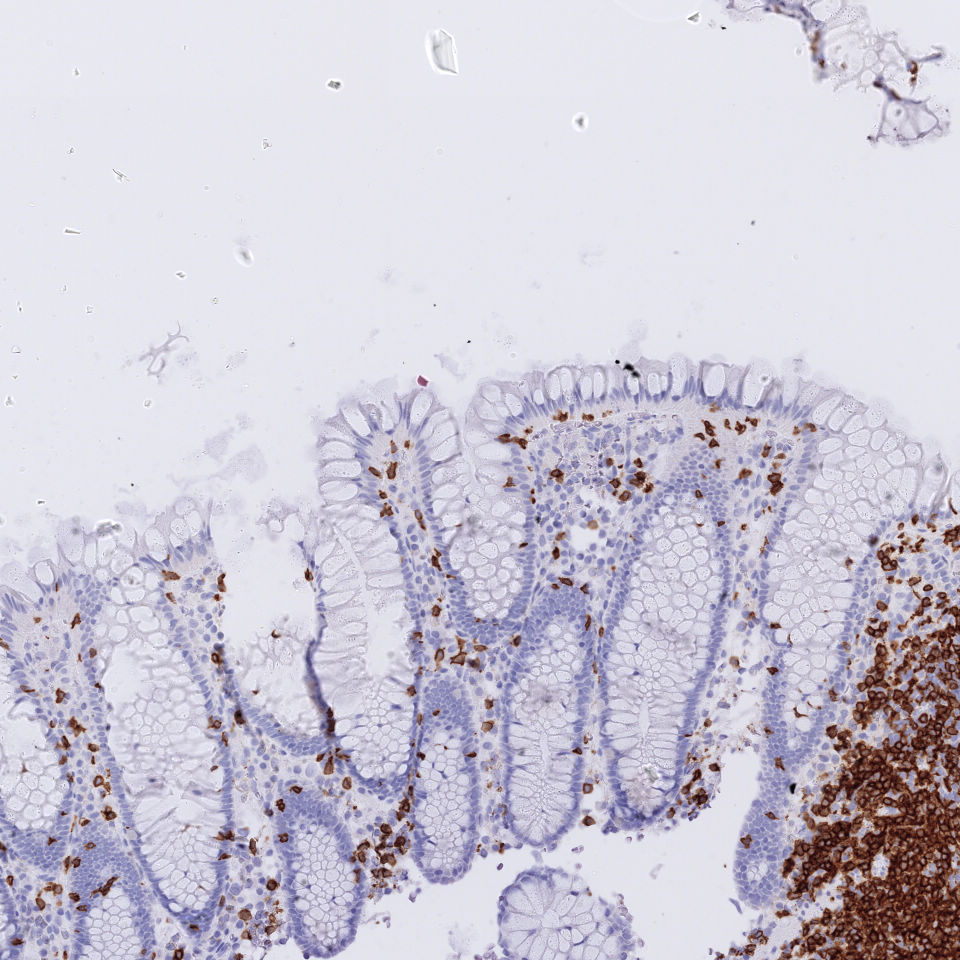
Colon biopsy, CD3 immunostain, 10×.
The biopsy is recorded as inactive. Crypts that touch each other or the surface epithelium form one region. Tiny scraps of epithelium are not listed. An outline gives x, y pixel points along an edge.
Epithelium makes up about 60% of the tissue, in 5 regions, 5 cut by the border.
Epithelium:
(959, 468) (949, 477) (941, 453) (927, 459) (882, 408) (871, 427) (870, 406) (840, 386) (772, 376) (747, 404) (750, 364) (725, 363) (714, 396) (707, 359) (535, 368) (485, 381) (462, 416) (427, 383) (391, 406) (376, 384) (374, 403) (351, 393) (320, 424) (322, 502) (306, 518) (288, 506) (315, 593) (302, 656) (311, 708) (289, 722) (269, 683) (246, 688) (254, 664) (230, 655) (229, 640) (224, 672) (254, 730) (296, 759) (334, 756) (360, 786) (402, 800) (410, 857) (429, 884) (472, 869) (484, 825) (476, 708) (452, 676) (422, 692) (427, 612) (379, 466) (382, 445) (398, 442) (455, 627) (480, 646) (514, 637) (497, 707) (504, 829) (546, 850) (575, 828) (597, 702) (607, 813) (640, 832) (681, 791) (729, 634) (744, 439) (754, 427) (788, 433) (797, 455) (754, 575) (770, 650) (758, 794) (732, 866) (739, 900) (765, 910) (785, 886) (793, 797) (848, 688) (883, 541) (958, 520); excluding (340, 535) (350, 542) (351, 550) (362, 569) (362, 574) (365, 576) (365, 589) (371, 591) (374, 596) (380, 596) (378, 601) (373, 603) (374, 609) (379, 611) (388, 603) (402, 601) (403, 613) (396, 623) (400, 629) (410, 624) (412, 625) (406, 631) (405, 647) (408, 663) (406, 664) (403, 659) (398, 658) (394, 662) (396, 667) (391, 668) (382, 676) (376, 674) (370, 675) (365, 669) (366, 660) (362, 657) (367, 652) (367, 644) (371, 640) (367, 632) (368, 622) (365, 619) (367, 615) (359, 617) (356, 613) (351, 615) (346, 612) (347, 609) (365, 607) (364, 602) (360, 602) (356, 598) (361, 593) (360, 585) (351, 586) (349, 584) (352, 580) (359, 577) (359, 571) (355, 569) (353, 560) (349, 558) (330, 575) (323, 571) (323, 565) (328, 559) (339, 556) (344, 559) (347, 556) (346, 551) (342, 553) (338, 552) (344, 548) (339, 540); excluding (912, 468) (916, 472) (915, 488) (910, 500) (907, 502) (899, 494) (899, 488) (903, 478) (904, 470) (907, 468); excluding (669, 410) (684, 422) (683, 440) (633, 517) (599, 636) (586, 594) (569, 581) (533, 601) (538, 516) (526, 437) (584, 413)
(211, 499) (203, 508) (199, 498) (183, 495) (164, 511) (145, 513) (144, 520) (154, 518) (146, 529) (164, 543) (149, 546) (146, 532) (134, 529) (131, 547) (114, 536) (105, 564) (98, 539) (121, 526) (88, 530) (75, 517) (57, 534) (56, 563) (32, 557) (23, 575) (15, 561) (1, 569) (0, 662) (9, 670) (0, 680) (12, 687) (4, 703) (13, 702) (6, 716) (37, 722) (45, 744) (24, 757) (6, 755) (0, 740) (0, 825) (22, 862) (60, 876) (78, 798) (74, 748) (48, 713) (21, 642) (61, 617) (76, 642) (91, 748) (131, 846) (129, 854) (97, 818) (78, 830) (67, 878) (69, 959) (158, 959) (151, 892) (189, 937) (203, 939) (222, 904) (236, 841) (247, 835) (238, 817) (231, 732) (171, 589) (212, 552); excluding (137, 811) (141, 801) (145, 798) (156, 797) (160, 799) (160, 802) (162, 802) (169, 795) (173, 795) (171, 789) (167, 794) (165, 793) (168, 784) (183, 791) (180, 796) (181, 799) (189, 799) (197, 803) (204, 809) (202, 811) (199, 811) (194, 819) (180, 821) (171, 810) (161, 815) (157, 819) (147, 814) (151, 810) (150, 808) (144, 812); excluding (169, 649) (170, 653) (166, 659) (159, 656) (157, 663) (143, 663) (140, 666) (148, 671) (148, 676) (141, 681) (150, 682) (146, 691) (147, 696) (143, 697) (137, 691) (136, 698) (132, 702) (120, 703) (115, 714) (112, 703) (105, 698) (105, 687) (101, 682) (111, 664) (114, 648) (120, 645) (128, 646) (137, 638) (141, 642) (140, 647) (147, 642) (157, 650); excluding (130, 609) (141, 606) (148, 607) (151, 610) (151, 616) (148, 619) (151, 621) (156, 618) (158, 621) (158, 626) (152, 630) (142, 631) (138, 627) (140, 620) (133, 620) (129, 612)
(0, 851) (0, 959) (24, 959) (26, 933)
(296, 784) (281, 794) (270, 816) (272, 843) (282, 863) (286, 930) (306, 959) (330, 959) (356, 940) (371, 898) (369, 876) (335, 805) (318, 790)
(499, 896) (497, 944) (505, 959) (633, 959) (637, 941) (628, 908) (595, 897) (588, 885) (578, 887) (579, 876) (563, 868) (527, 869)